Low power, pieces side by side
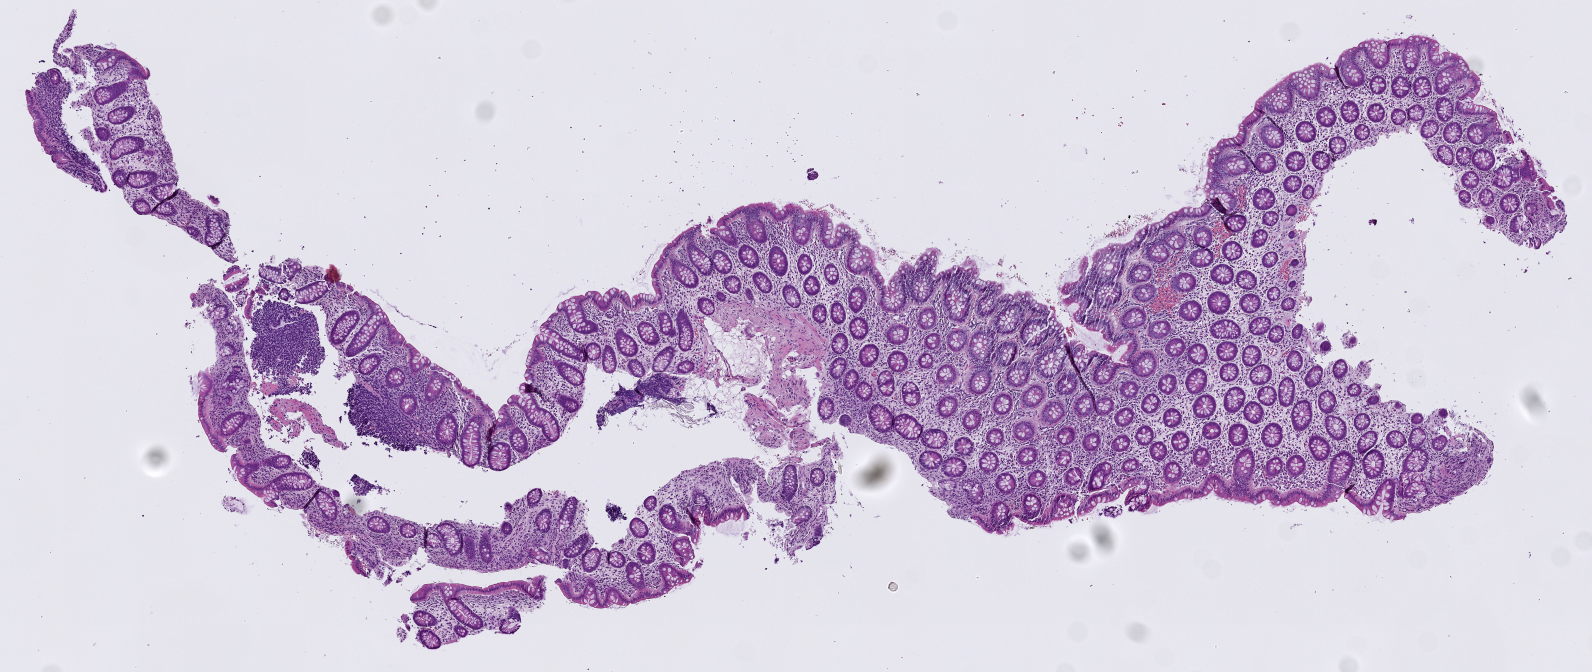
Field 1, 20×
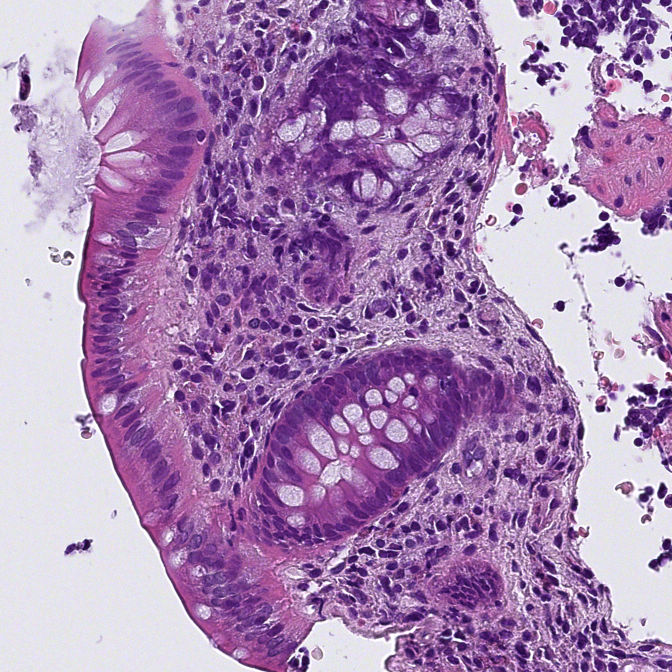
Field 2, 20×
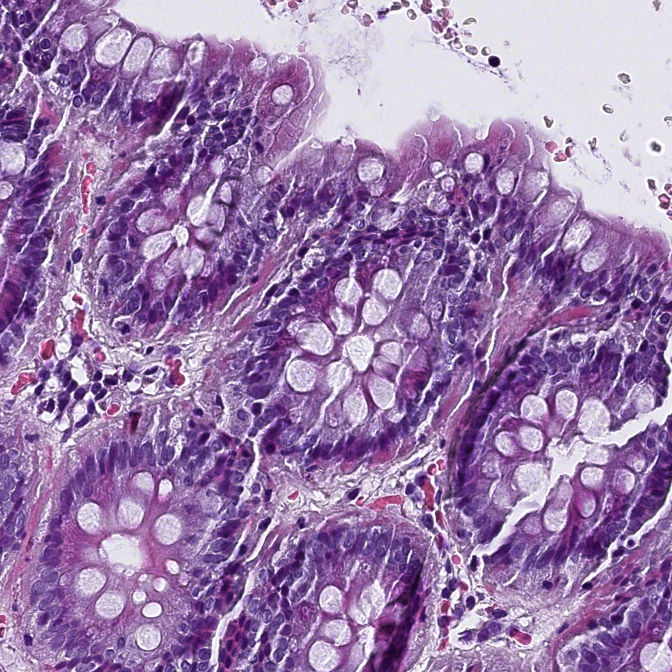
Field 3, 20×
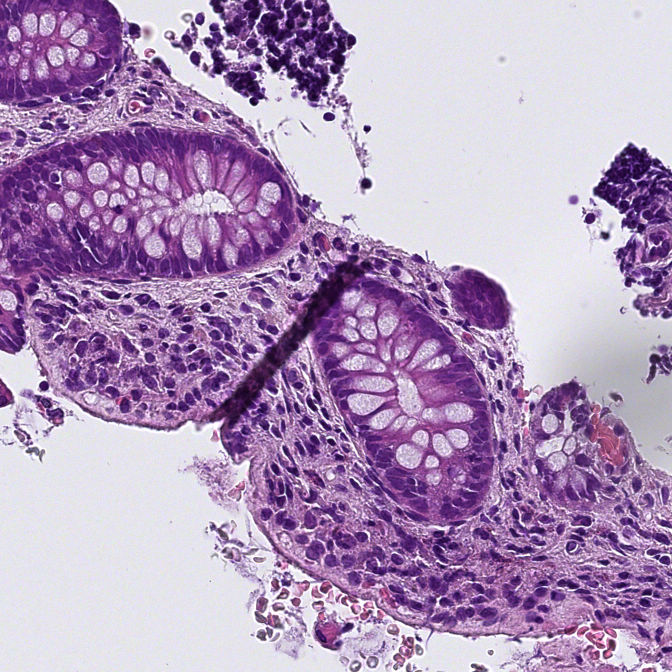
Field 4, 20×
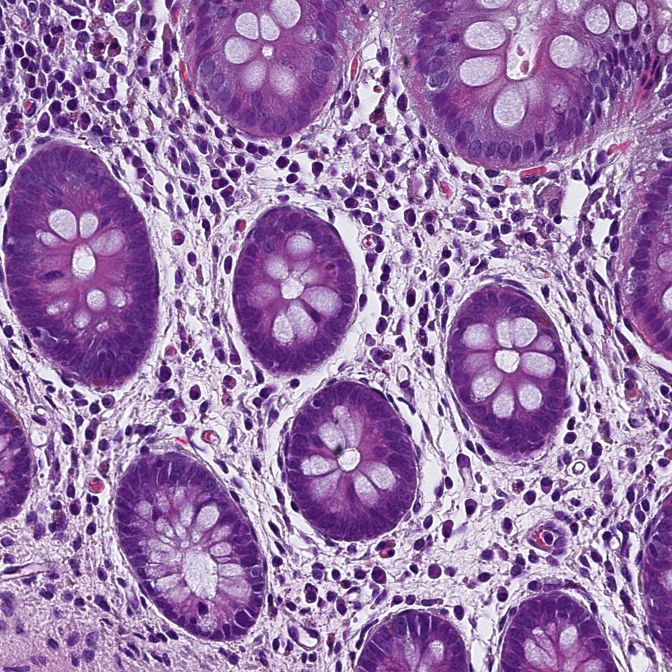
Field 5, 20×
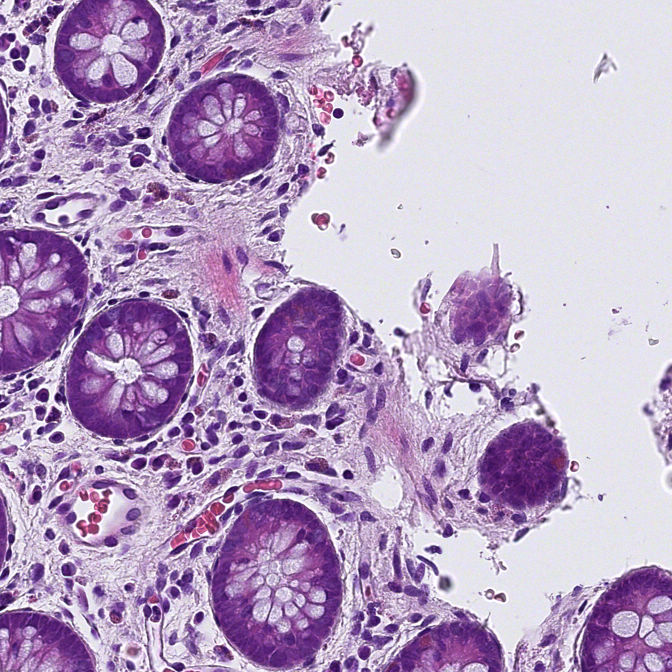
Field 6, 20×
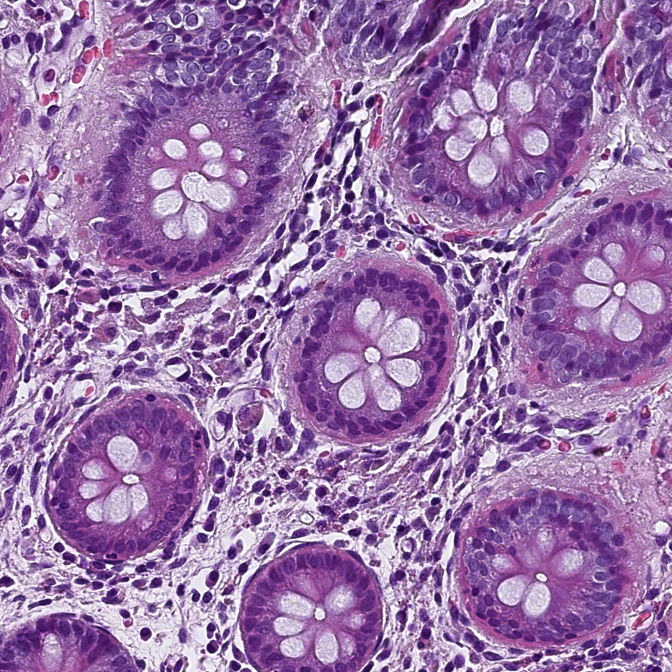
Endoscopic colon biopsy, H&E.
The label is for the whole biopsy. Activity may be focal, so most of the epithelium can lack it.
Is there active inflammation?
Colonic mucosa without active inflammation.